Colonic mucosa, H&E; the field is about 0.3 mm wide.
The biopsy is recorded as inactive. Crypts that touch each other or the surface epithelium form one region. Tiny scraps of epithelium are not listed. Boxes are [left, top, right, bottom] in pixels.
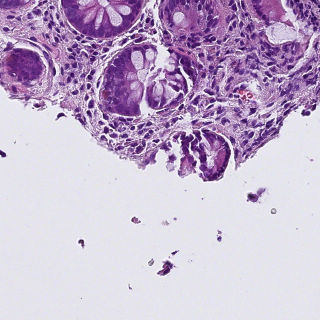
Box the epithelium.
[6, 49, 44, 85]
[62, 0, 145, 39]
[101, 42, 198, 117]
[161, 0, 225, 48]
[246, 0, 294, 28]
[179, 130, 232, 181]
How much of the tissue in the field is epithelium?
About 30%.